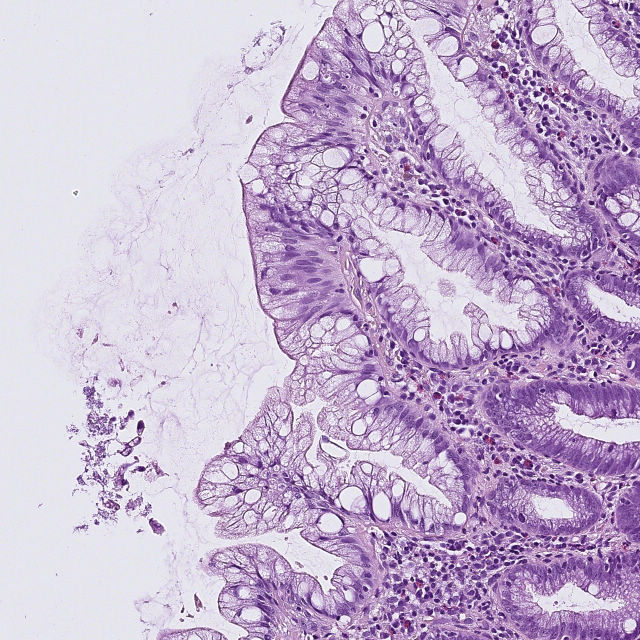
Colonic mucosa, H&E; the field is about 0.6 mm wide.
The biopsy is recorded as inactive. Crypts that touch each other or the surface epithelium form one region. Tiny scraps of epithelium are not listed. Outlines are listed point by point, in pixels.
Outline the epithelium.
478,0 339,0 280,103 287,120 245,162 257,172 245,183 257,292 282,311 273,320 297,368 269,389 243,440 205,464 193,500 218,518 219,538 298,529 345,562 325,593 269,546 209,553 203,570 224,581 217,608 246,632 238,639 275,639 280,603 333,621 359,610 380,577 352,518 438,540 471,513 477,475 390,390 351,302 343,247 392,333 430,366 461,371 558,348 569,334 547,288 450,214 394,195 363,141 371,113 396,103 423,157 508,236 559,258 597,250 601,222 577,180 464,43; excluding 341,492 346,488 356,487 361,491 362,498 365,502 365,504 362,507 357,505 353,505 351,507 351,509 348,510 341,504 340,501; excluding 337,465 349,459 348,458 350,450 364,451 367,447 378,450 386,449 392,455 400,456 402,458 401,462 402,466 409,470 412,470 423,479 426,478 449,500 452,505 450,507 441,503 436,497 432,495 422,494 418,492 416,487 411,482 407,481 396,472 388,473 387,468 385,466 380,465 368,459 357,460 351,466 348,472 341,471; excluding 317,424 319,426 320,429 324,432 324,434 320,438 320,440 318,443 317,453 316,454 317,459 323,462 326,466 326,471 325,473 321,476 319,476 316,474 315,467 307,460 306,457 306,454 311,447 314,439 315,425; excluding 330,404 327,407 324,407 320,411 316,419 314,419 311,416 311,414 308,412 303,413 299,417 298,423 296,425 294,424 294,413 291,407 292,402 297,405 302,406 307,403 312,402 316,396 319,396; excluding 373,227 376,226 385,232 396,231 418,237 424,235 422,250 438,267 447,272 464,272 476,290 493,294 505,303 518,304 518,318 525,322 524,331 528,339 524,341 517,330 504,326 494,330 488,315 472,304 464,312 472,325 470,346 457,332 452,335 449,344 444,339 434,341 427,324 427,312 430,309 424,305 416,286 403,282 405,272 400,266 399,256 387,242 383,242 373,233; excluding 370,23 378,23 382,29 384,37 383,46 380,50 374,52 368,50 363,42 364,30; excluding 403,15 413,21 431,18 439,24 438,30 427,36 427,43 436,50 445,38 453,37 456,40 453,53 439,55 457,76 465,58 475,63 477,68 460,78 463,85 487,112 501,138 525,161 525,172 533,194 548,215 569,233 567,235 549,233 518,221 514,208 491,183 484,184 484,177 474,164 464,164 458,144 444,148 435,144 441,123 432,103 434,95 424,54 411,28 402,19
516,0 522,37 536,62 584,101 607,113 629,144 639,149 639,87 635,84 636,95 623,101 592,82 585,70 577,68 573,55 562,44 551,0
573,0 588,20 591,34 617,71 624,75 633,75 639,80 639,51 604,0
606,159 592,174 599,207 622,239 639,254 639,168 615,158
482,395 482,409 488,419 535,453 601,477 639,473 639,442 604,442 555,422 559,405 593,420 639,420 639,389 537,379 523,384 503,381
567,277 565,293 580,318 611,339 631,343 639,341 639,319 638,322 622,322 603,314 588,296 588,285 592,284 623,300 628,306 639,309 638,283 612,273 580,270
487,494 493,516 545,538 584,532 602,511 598,498 586,488 539,479 503,478; excluding 532,498 539,496 561,499 572,510 573,516 571,518 543,518 536,511
638,481 623,494 616,511 616,519 621,531 630,540 639,544
228,639 222,632 211,627 195,626 182,629 170,628 161,629 156,639
639,554 614,550 597,558 523,561 505,574 498,600 513,625 532,639 635,639; excluding 533,597 550,596 557,593 567,583 571,583 586,592 589,592 592,587 595,587 600,599 609,600 617,598 622,600 624,605 617,609 591,611 588,613 576,611 549,612 534,601
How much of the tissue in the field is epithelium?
About 60%.